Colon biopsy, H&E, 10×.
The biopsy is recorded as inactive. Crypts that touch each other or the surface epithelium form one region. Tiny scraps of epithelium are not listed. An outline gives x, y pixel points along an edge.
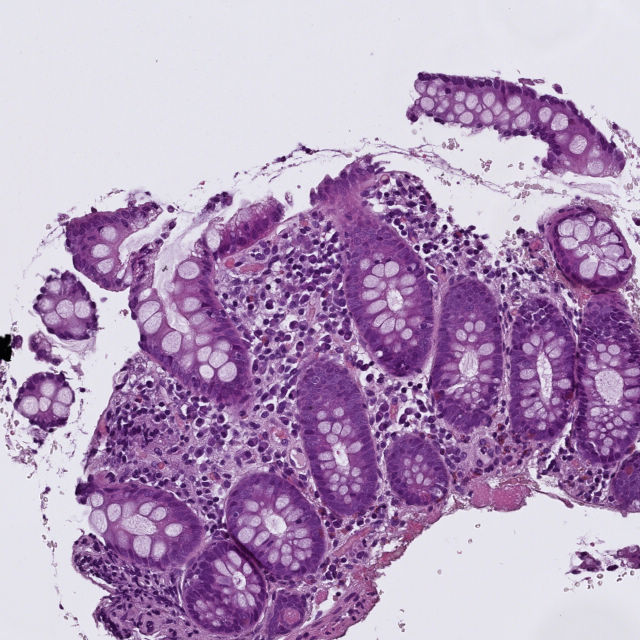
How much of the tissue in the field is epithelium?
About 50%.
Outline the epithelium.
414,84 417,97 406,110 411,121 424,115 507,139 534,137 547,145 543,168 557,176 617,178 626,166 621,150 569,101 498,78 422,73
75,219 66,229 65,241 72,263 101,288 128,291 141,349 194,392 230,408 248,405 254,389 250,358 218,301 216,264 270,234 280,224 284,206 271,198 239,210 225,222 210,223 176,267 164,296 156,287 154,265 163,241 156,238 125,261 123,243 155,216 156,204 132,204
365,154 327,176 310,202 333,214 343,231 348,310 368,351 384,370 406,378 421,371 429,356 434,292 411,247 360,201 380,168
588,201 560,209 548,229 560,272 589,295 579,340 545,297 532,296 516,311 509,417 516,436 550,442 574,412 583,459 609,466 633,449 639,434 639,326 621,293 635,266 609,211
39,372 18,391 14,408 31,424 41,429 60,427 70,416 76,394 64,376
50,277 35,297 34,311 47,331 69,343 88,339 99,322 98,308 91,295 70,273
312,360 296,393 308,467 326,506 358,516 373,504 380,483 366,403 346,367
473,279 452,285 441,300 430,374 440,414 464,434 489,419 504,372 499,302 485,284
76,489 78,502 90,509 91,530 111,552 156,570 180,565 203,538 199,517 162,490 114,484 102,475 91,475
276,474 251,473 234,487 227,499 225,538 209,546 185,573 186,612 212,635 239,634 260,621 269,599 266,575 301,579 315,572 325,555 326,538 314,507 292,482
407,434 391,447 386,458 390,485 398,497 412,507 439,505 449,494 451,482 448,471 432,444 421,437
639,452 621,466 610,484 612,503 623,514 639,513
305,595 290,590 278,592 271,615 264,627 267,635 274,638 288,635 305,622 311,609